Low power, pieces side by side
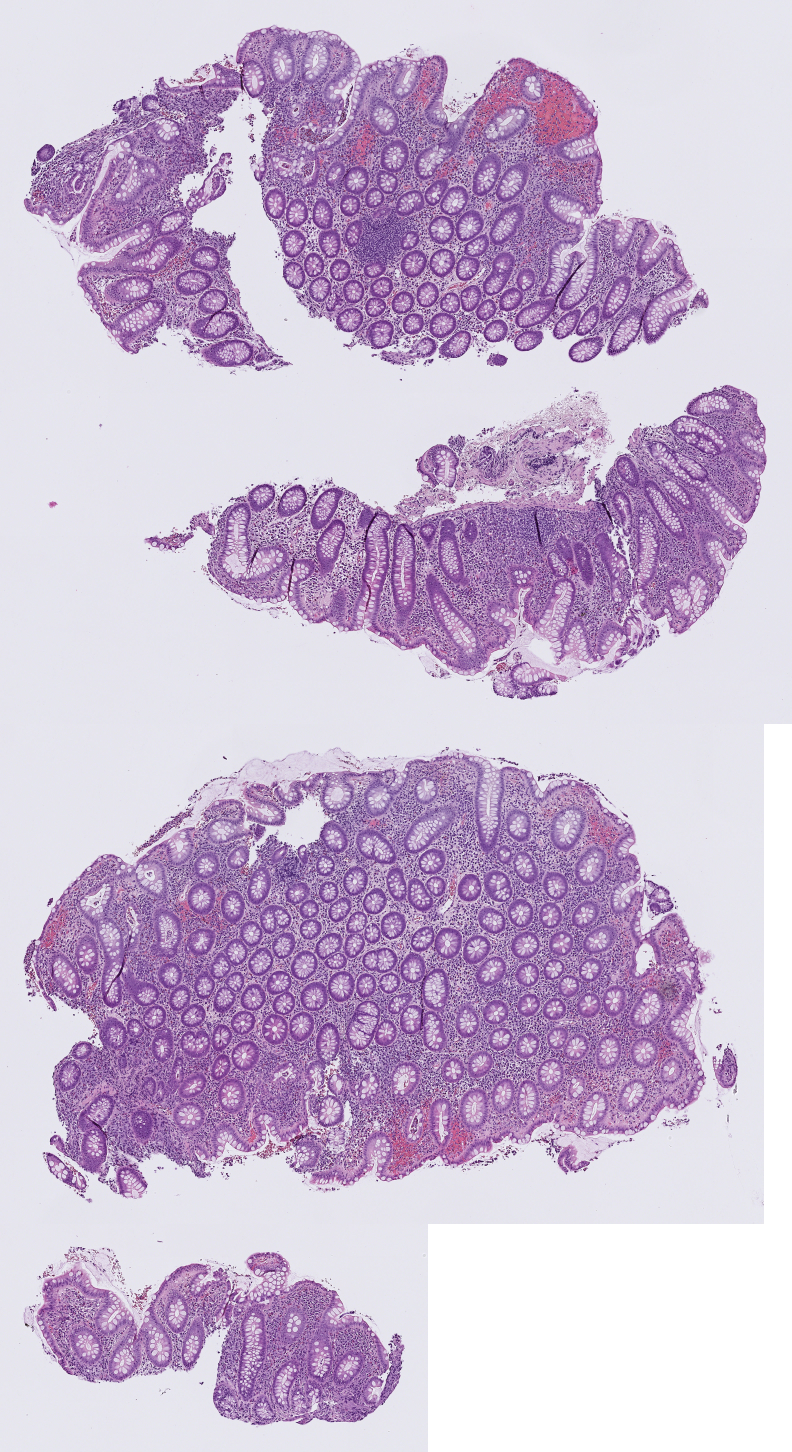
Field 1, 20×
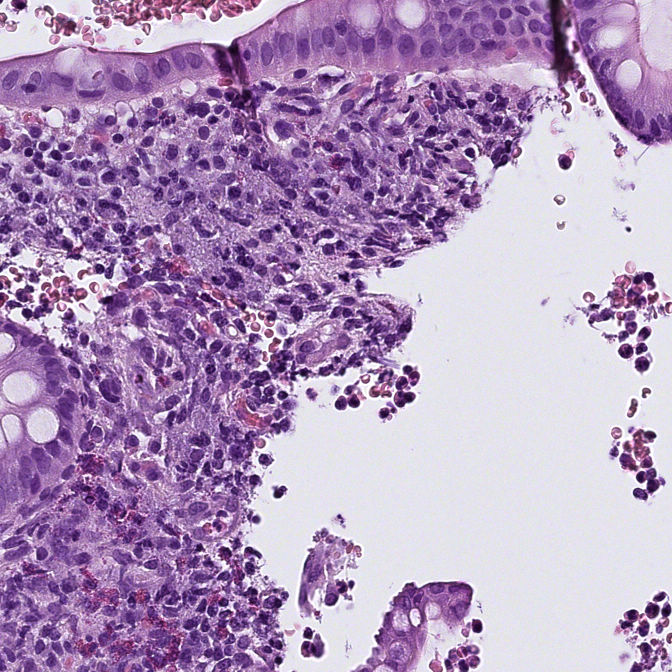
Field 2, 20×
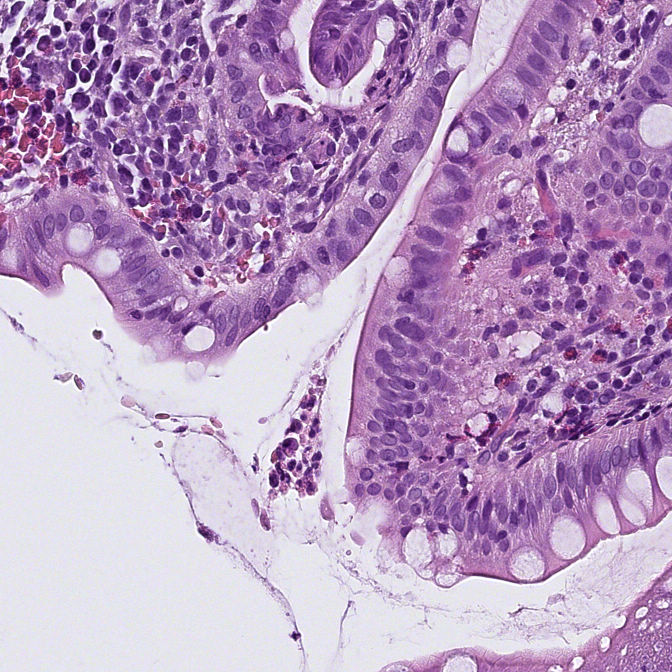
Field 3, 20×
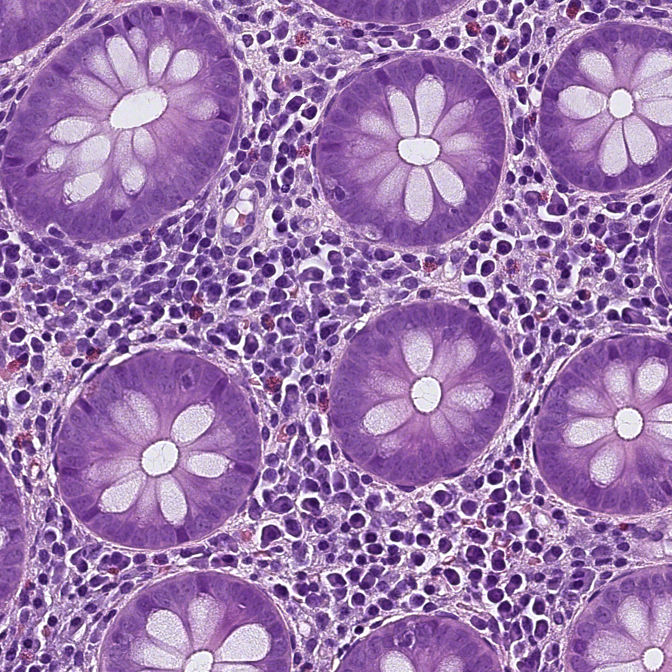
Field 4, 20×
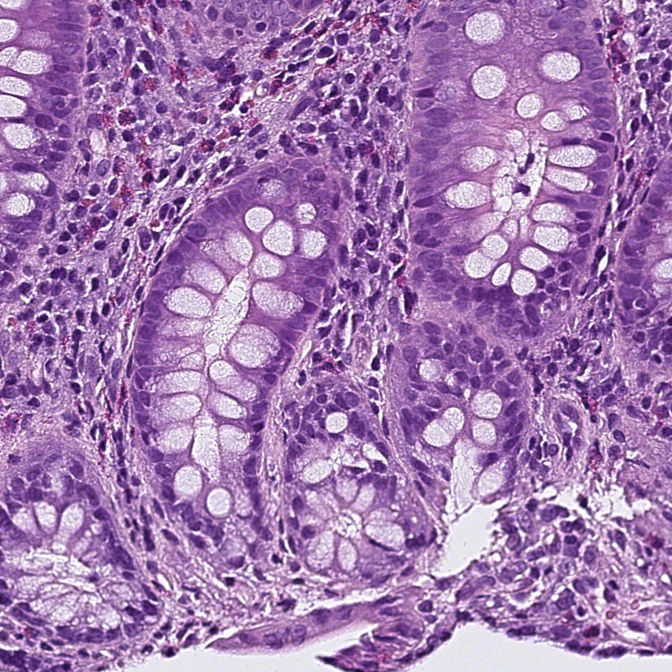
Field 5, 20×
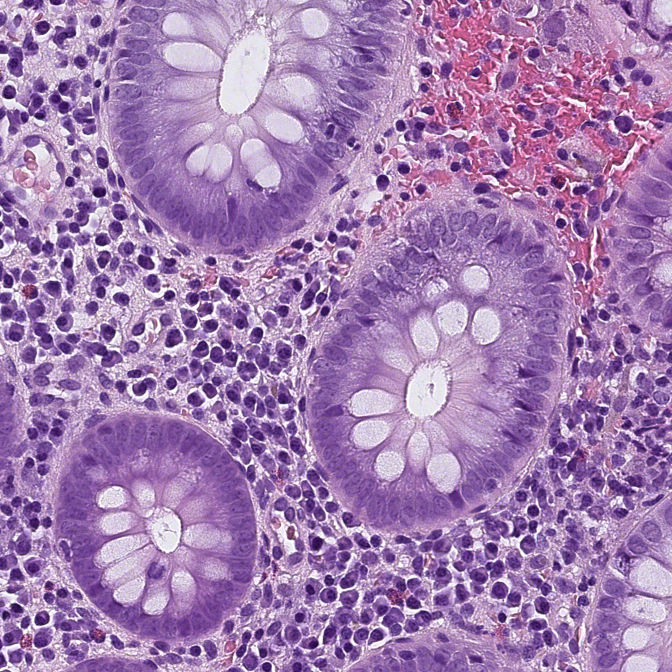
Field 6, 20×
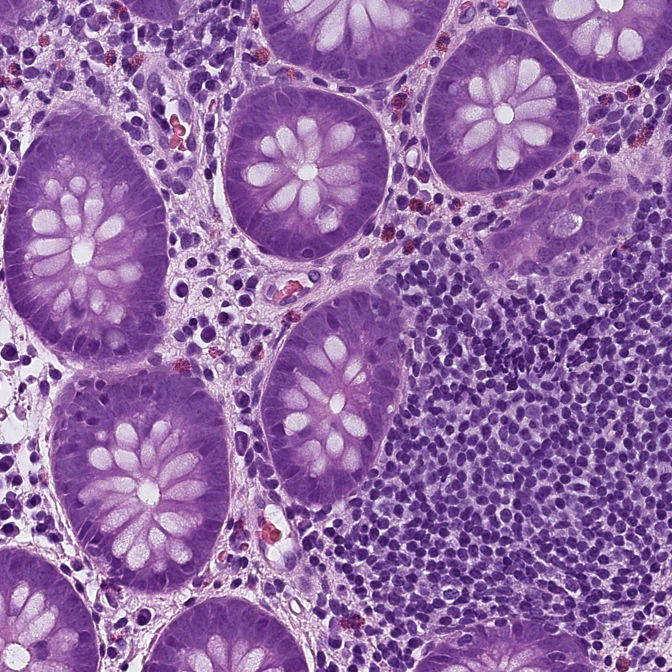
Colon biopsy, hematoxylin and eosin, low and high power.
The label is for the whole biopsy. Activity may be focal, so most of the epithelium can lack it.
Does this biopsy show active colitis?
Inflammatory bowel disease, active.